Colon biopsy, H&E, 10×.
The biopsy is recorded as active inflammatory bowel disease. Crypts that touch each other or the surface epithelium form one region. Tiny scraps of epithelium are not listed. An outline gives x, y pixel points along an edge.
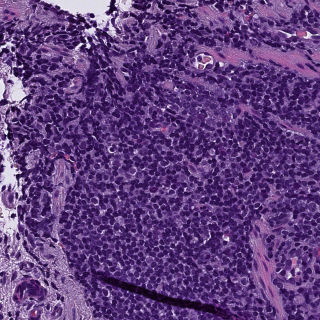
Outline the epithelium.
There is no epithelium in this field.